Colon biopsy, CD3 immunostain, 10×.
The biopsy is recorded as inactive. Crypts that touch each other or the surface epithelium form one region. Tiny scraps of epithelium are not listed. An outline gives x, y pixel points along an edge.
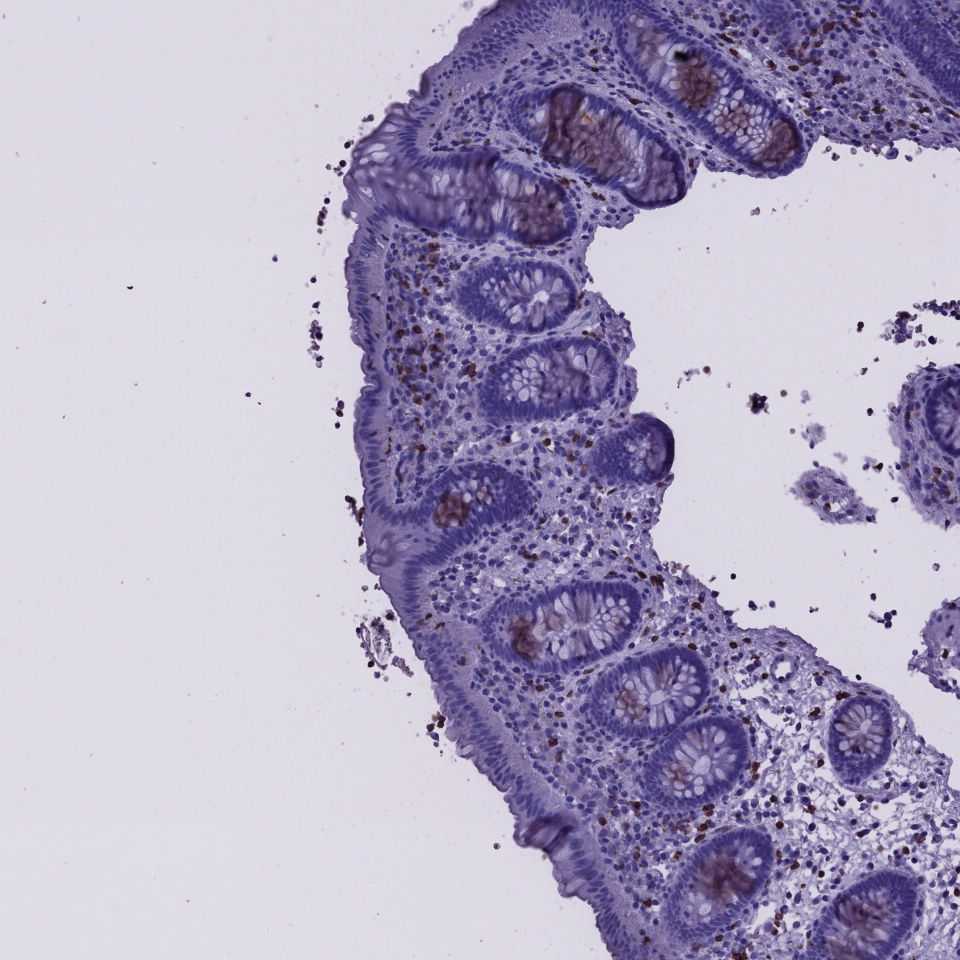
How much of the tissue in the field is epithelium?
About 45%.
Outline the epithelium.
(499, 0) (460, 33) (409, 100) (394, 103) (359, 141) (344, 180) (342, 211) (356, 225) (345, 277) (351, 338) (362, 351) (364, 376) (354, 443) (364, 489) (359, 513) (366, 560) (383, 579) (424, 662) (449, 740) (503, 794) (517, 835) (549, 858) (560, 895) (591, 908) (613, 959) (671, 959) (671, 950) (698, 947) (741, 917) (769, 878) (771, 841) (743, 828) (699, 846) (674, 879) (660, 924) (652, 929) (631, 910) (587, 827) (562, 808) (473, 688) (471, 665) (480, 643) (493, 656) (534, 672) (569, 674) (621, 651) (639, 627) (643, 601) (627, 583) (592, 580) (498, 599) (473, 629) (432, 611) (429, 577) (483, 529) (530, 514) (537, 497) (529, 483) (504, 468) (473, 462) (451, 469) (418, 503) (393, 500) (393, 419) (381, 362) (384, 244) (396, 224) (476, 241) (503, 237) (529, 247) (573, 237) (578, 214) (559, 182) (489, 148) (433, 153) (428, 140) (466, 88) (496, 78) (530, 49) (596, 27) (612, 35) (623, 61) (664, 106) (751, 171) (782, 176) (802, 165) (806, 151) (793, 119) (720, 54) (678, 31) (664, 12) (665, 0)
(508, 99) (505, 113) (514, 130) (574, 173) (640, 208) (671, 205) (684, 196) (687, 183) (678, 153) (601, 95) (563, 83)
(737, 0) (757, 15) (775, 49) (786, 56) (795, 52) (797, 30) (787, 0)
(871, 0) (889, 40) (959, 108) (959, 47) (929, 14) (925, 0)
(447, 295) (450, 304) (465, 317) (519, 334) (540, 334) (561, 326) (577, 306) (577, 288) (570, 275) (559, 265) (536, 260) (494, 258) (471, 265)
(617, 360) (605, 344) (582, 336) (516, 349) (480, 385) (479, 411) (497, 423) (537, 423) (596, 408) (614, 394)
(950, 379) (932, 391) (926, 401) (925, 417) (940, 449) (959, 457) (959, 379)
(670, 429) (646, 418) (603, 437) (586, 461) (590, 479) (606, 486) (651, 485) (661, 479) (674, 458)
(670, 645) (605, 673) (584, 707) (616, 737) (665, 735) (666, 743) (644, 766) (644, 793) (667, 810) (699, 809) (733, 789) (746, 769) (749, 745) (744, 729) (726, 717) (687, 722) (709, 694) (710, 677) (694, 651)
(873, 697) (850, 699) (836, 710) (828, 725) (827, 752) (833, 771) (846, 785) (868, 780) (891, 755) (892, 715)
(916, 881) (896, 870) (880, 870) (839, 894) (816, 921) (805, 959) (887, 959) (914, 924)